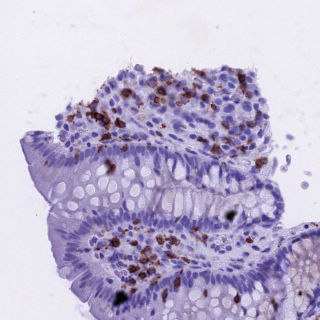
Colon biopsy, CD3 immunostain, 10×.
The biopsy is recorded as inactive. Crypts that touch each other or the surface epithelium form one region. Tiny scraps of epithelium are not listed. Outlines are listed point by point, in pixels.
Epithelium makes up about 55% of the tissue, in 1 region, 1 cut by the border.
Epithelium:
(21, 139) (49, 207) (57, 272) (94, 319) (305, 319) (315, 308) (319, 227) (240, 273) (188, 270) (129, 289) (91, 255) (92, 236) (126, 224) (191, 234) (275, 226) (285, 205) (270, 181) (150, 143) (67, 151) (41, 130)